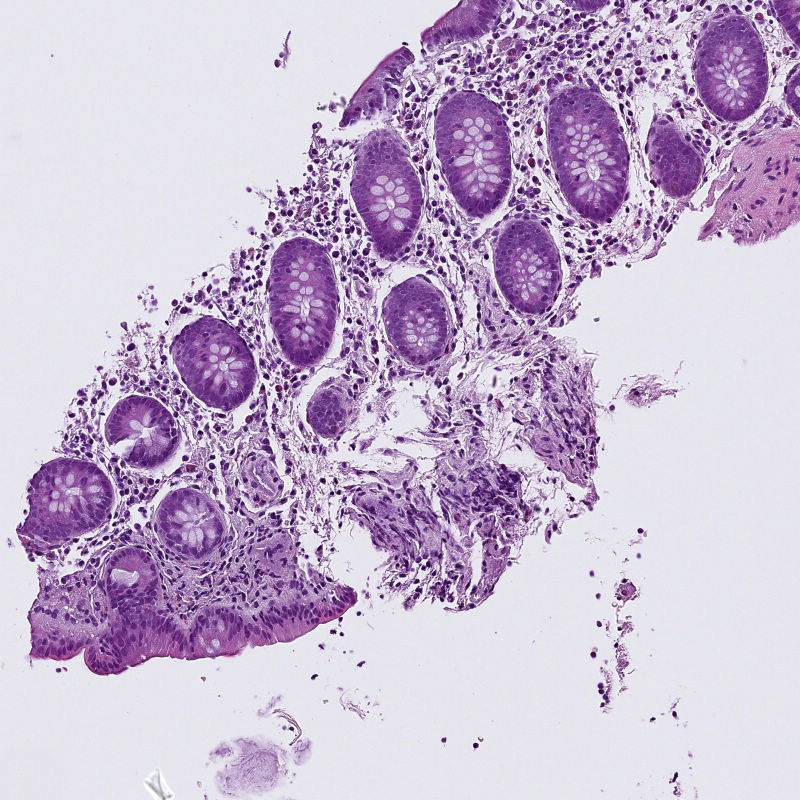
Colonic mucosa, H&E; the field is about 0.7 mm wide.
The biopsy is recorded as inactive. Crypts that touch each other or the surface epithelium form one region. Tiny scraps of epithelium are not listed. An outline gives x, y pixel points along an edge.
Epithelium:
410,49 402,47 379,64 349,101 339,123 340,127 346,127 352,120 360,117 372,117 386,104 399,98 399,88 405,71 415,58
507,0 462,0 422,33 421,44 432,51 485,35
463,92 440,109 435,146 453,197 468,214 481,218 493,213 509,192 512,143 506,119 495,104
565,88 549,105 552,166 568,203 582,217 603,222 625,198 629,149 615,110 595,88
660,121 649,132 649,159 666,193 676,198 689,196 699,184 703,160 675,128
731,16 714,22 704,34 695,56 695,79 709,110 737,123 761,106 770,78 766,49 758,32 746,19
773,0 778,20 799,48 799,0
299,237 284,243 271,261 268,302 283,353 306,367 321,361 331,348 340,293 323,247
378,130 364,142 357,156 351,194 376,252 390,257 413,237 422,217 424,197 401,142 388,131
514,221 498,240 493,255 494,273 512,306 538,315 555,299 562,277 561,258 552,237 541,226 529,220
203,316 174,339 173,360 191,391 214,408 238,407 255,387 258,371 253,354 232,326 221,319
408,279 392,289 383,316 388,336 400,355 420,367 434,361 444,350 449,335 448,310 440,291
98,466 71,458 44,465 30,482 22,531 55,543 96,530 115,501 112,484
130,396 111,412 105,435 111,445 124,440 133,441 123,454 132,466 148,470 158,468 176,454 182,437 160,403 149,397
181,488 172,491 161,503 157,513 158,533 176,553 198,561 210,556 222,543 226,525 211,497
326,389 318,392 309,402 307,420 317,434 329,438 338,434 345,426 348,414 342,395
31,654 54,661 81,655 86,666 100,676 120,674 152,658 227,658 246,647 294,641 339,618 356,603 357,593 348,585 338,585 331,594 281,598 255,615 222,605 208,606 184,624 159,607 157,565 148,553 131,546 116,552 104,571 110,607 107,627 91,635 33,620
Epithelium makes up about 30% of the tissue, in 17 regions, 2 cut by the border.